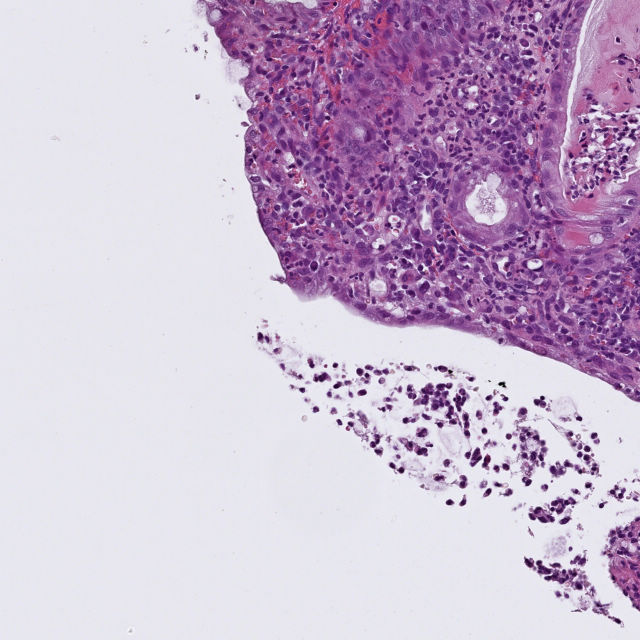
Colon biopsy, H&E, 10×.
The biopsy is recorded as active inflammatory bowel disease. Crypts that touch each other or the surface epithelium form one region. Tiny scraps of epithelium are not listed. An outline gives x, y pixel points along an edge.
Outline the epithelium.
205,15 228,55 247,68 265,35 289,25 316,24 341,0 207,0
513,0 403,0 399,30 357,65 344,88 333,140 354,177 377,163 375,122 398,80 453,60
568,0 557,44 558,61 549,82 548,105 537,126 537,185 556,252 572,272 586,276 615,254 626,222 639,209 639,168 611,189 602,184 584,197 565,197 561,162 570,116 569,90 583,23 594,1
499,154 482,158 457,176 447,207 456,230 483,246 512,237 532,224 517,173; excluding 490,179 498,181 495,190 505,205 505,213 496,222 480,222 467,207 467,201 477,185 485,184
286,273 287,284 296,293 312,300 330,296 351,312 366,320 395,328 419,327 430,329 442,327 486,338 499,345 517,347 537,356 563,363 590,377 596,378 622,393 628,399 639,403 639,387 623,384 608,377 600,370 508,335 494,324 457,316 440,309 404,308 394,305 375,304 364,299 349,283 337,279 327,270 293,270
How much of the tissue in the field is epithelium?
About 20%.